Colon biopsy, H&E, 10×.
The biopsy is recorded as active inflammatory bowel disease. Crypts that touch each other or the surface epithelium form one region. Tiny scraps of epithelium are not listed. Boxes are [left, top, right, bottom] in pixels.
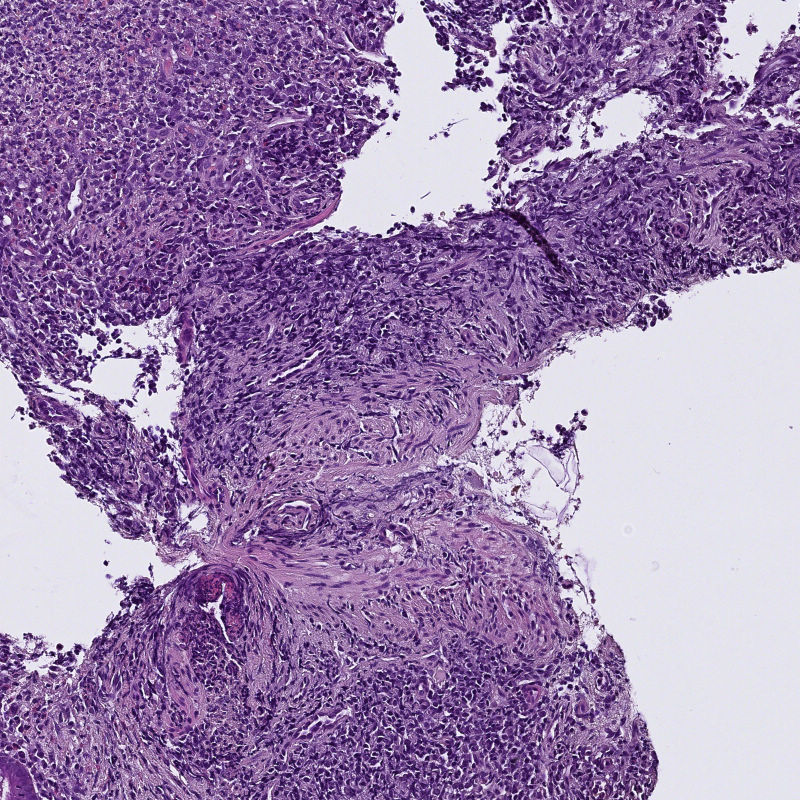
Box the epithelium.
[0, 757, 39, 799]
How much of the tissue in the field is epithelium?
Under 5%.